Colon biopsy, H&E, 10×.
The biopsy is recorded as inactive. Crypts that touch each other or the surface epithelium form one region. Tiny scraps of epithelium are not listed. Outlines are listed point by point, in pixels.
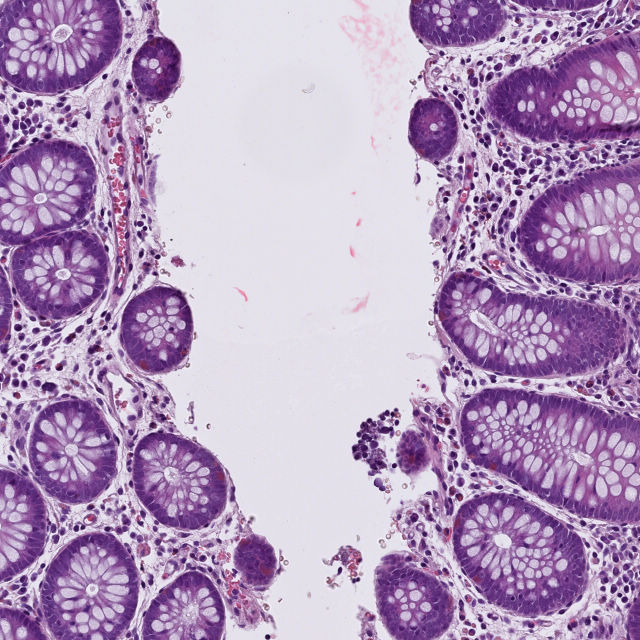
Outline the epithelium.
(0, 8) (0, 74) (26, 92) (53, 95) (90, 82) (121, 44) (116, 0) (9, 0)
(163, 37) (146, 42) (132, 63) (135, 85) (143, 95) (154, 101) (163, 100) (171, 94) (182, 69) (182, 58) (177, 48)
(428, 98) (421, 100) (412, 110) (408, 138) (419, 155) (438, 161) (448, 156) (456, 146) (460, 125) (448, 103)
(409, 8) (415, 33) (444, 48) (482, 45) (506, 23) (504, 10) (495, 0) (412, 0)
(639, 31) (514, 71) (490, 91) (489, 112) (534, 141) (639, 138)
(509, 0) (524, 7) (548, 11) (578, 11) (594, 7) (607, 0)
(50, 140) (0, 172) (0, 241) (18, 247) (11, 276) (22, 302) (38, 315) (65, 319) (100, 297) (110, 262) (94, 235) (67, 231) (93, 205) (95, 164) (79, 145)
(639, 160) (590, 170) (542, 194) (518, 229) (528, 262) (575, 283) (639, 281)
(0, 266) (0, 343) (10, 329) (13, 309) (13, 299) (8, 281)
(171, 285) (156, 286) (133, 298) (124, 310) (120, 341) (130, 358) (141, 369) (156, 375) (179, 365) (188, 355) (194, 337) (191, 307) (183, 293)
(438, 297) (445, 331) (483, 370) (530, 379) (580, 376) (626, 344) (618, 314) (581, 300) (503, 291) (471, 273) (450, 277)
(0, 468) (0, 582) (20, 574) (39, 558) (48, 530) (48, 510) (36, 486)
(50, 405) (37, 417) (29, 460) (50, 495) (80, 505) (110, 486) (118, 471) (118, 448) (101, 411) (88, 400)
(149, 434) (134, 454) (132, 480) (138, 498) (171, 528) (193, 531) (209, 524) (228, 498) (221, 465) (211, 452) (180, 435)
(408, 431) (398, 444) (397, 458) (404, 472) (412, 476) (420, 473) (428, 465) (429, 456) (427, 447) (420, 436) (413, 431)
(461, 507) (453, 526) (454, 557) (488, 601) (531, 618) (571, 604) (585, 591) (589, 576) (583, 542) (566, 524) (503, 492) (478, 496)
(466, 404) (460, 434) (474, 463) (572, 514) (639, 525) (639, 418) (507, 387)
(0, 607) (0, 639) (48, 639) (41, 626) (27, 613) (16, 608)
(115, 537) (100, 532) (80, 536) (51, 563) (40, 587) (40, 604) (56, 639) (119, 639) (128, 628) (140, 596) (140, 577)
(213, 582) (199, 572) (188, 572) (166, 587) (144, 616) (142, 639) (221, 639) (227, 617)
(251, 536) (238, 545) (234, 562) (248, 583) (263, 586) (272, 580) (277, 560) (272, 547) (265, 540)
(387, 555) (376, 570) (375, 581) (385, 627) (395, 639) (436, 639) (449, 628) (455, 614) (450, 594) (401, 554)
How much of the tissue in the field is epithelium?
About 55%.